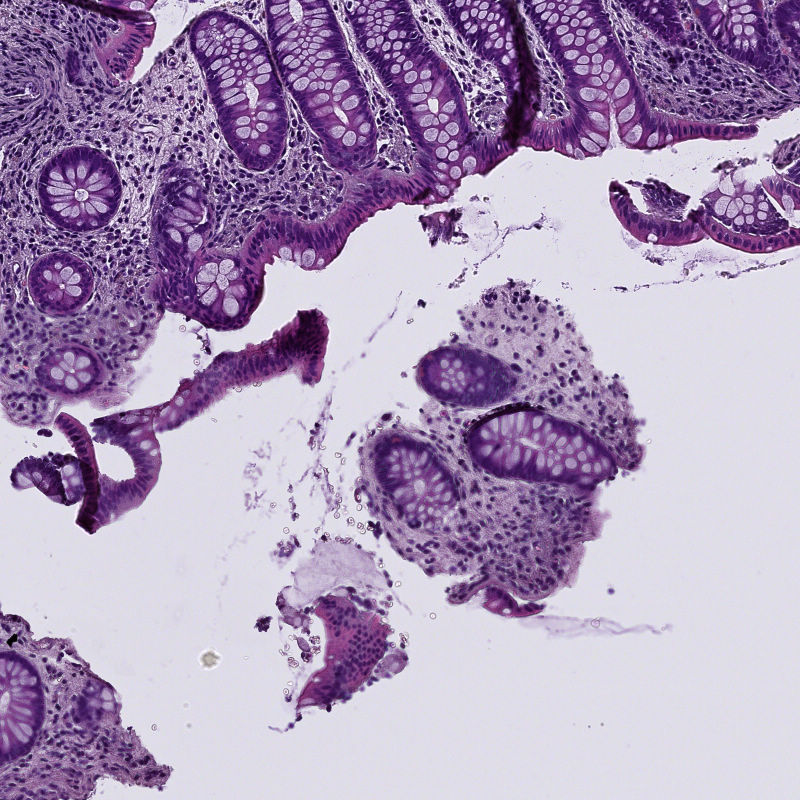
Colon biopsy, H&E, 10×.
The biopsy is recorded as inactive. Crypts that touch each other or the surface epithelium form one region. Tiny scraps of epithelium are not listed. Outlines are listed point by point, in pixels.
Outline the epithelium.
159,0 100,0 101,15 121,25 120,33 99,56 111,84 127,81 135,73 155,35 153,9
147,296 156,306 185,311 212,329 238,330 257,309 265,267 276,259 322,270 339,256 350,235 379,211 400,203 444,203 465,177 486,174 520,147 579,160 603,153 614,127 627,147 648,152 699,139 749,140 757,128 679,119 652,110 601,0 523,0 535,30 562,69 570,101 567,116 542,118 541,79 515,4 435,0 471,51 489,61 505,83 504,127 497,133 479,131 470,122 455,75 420,32 408,0 345,0 357,44 394,99 416,145 407,172 374,170 369,162 378,142 375,117 329,0 264,0 269,42 242,19 211,9 190,25 189,45 205,75 221,131 241,163 262,171 280,158 289,127 285,84 319,137 327,161 346,173 349,182 341,206 319,222 269,216 240,249 209,250 213,215 207,196 190,169 172,162 162,174 153,204 151,238 158,272
619,0 625,9 658,39 669,45 677,44 681,40 683,29 673,0
689,0 718,50 772,83 784,80 785,61 768,31 761,0
787,0 775,11 775,24 783,42 799,62 799,0
57,252 36,264 31,270 28,284 33,298 43,311 66,317 78,311 88,300 94,280 82,260 66,252
71,147 42,169 38,194 54,224 76,234 92,233 113,218 123,188 118,171 101,152 88,146
459,209 440,211 432,215 421,216 419,218 421,227 424,230 430,230 433,233 433,236 430,240 430,243 433,246 439,239 449,241 452,238 458,237 460,235 457,230 457,223 462,217 462,213
799,245 799,227 791,227 783,217 784,212 799,211 799,160 787,180 772,177 752,187 739,181 732,193 711,192 703,208 682,222 644,213 623,186 614,182 609,187 610,205 621,224 648,244 678,247 711,239 752,255
325,318 315,311 300,313 270,340 221,353 206,369 185,379 168,401 97,418 92,425 97,438 130,456 130,478 115,480 101,474 87,428 62,410 53,418 54,426 73,452 22,461 12,471 12,486 20,491 35,488 66,506 80,503 78,523 86,531 96,532 138,507 154,488 163,461 159,434 179,428 236,388 293,372 305,385 316,384 325,365
40,360 34,372 36,380 53,396 67,402 91,398 106,377 97,356 81,345 59,345
418,367 418,381 430,396 471,409 502,402 519,384 503,361 466,346 440,347
379,436 372,444 371,469 398,518 427,536 450,532 451,513 462,497 455,475 429,443 399,432
469,430 469,457 502,479 568,486 590,498 618,464 611,449 579,425 526,403 488,414
366,601 340,595 318,599 316,614 325,628 322,668 300,694 301,707 322,709 353,693 391,646 390,628
481,605 482,609 492,615 521,621 531,618 543,608 532,601 520,605 509,593 497,586 491,586 485,591
10,650 0,650 0,766 32,750 47,711 39,671
98,676 92,676 83,684 76,702 76,718 80,725 89,731 98,730 104,724 116,722 121,715 121,704 117,700 116,690 110,683
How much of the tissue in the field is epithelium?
About 45%.